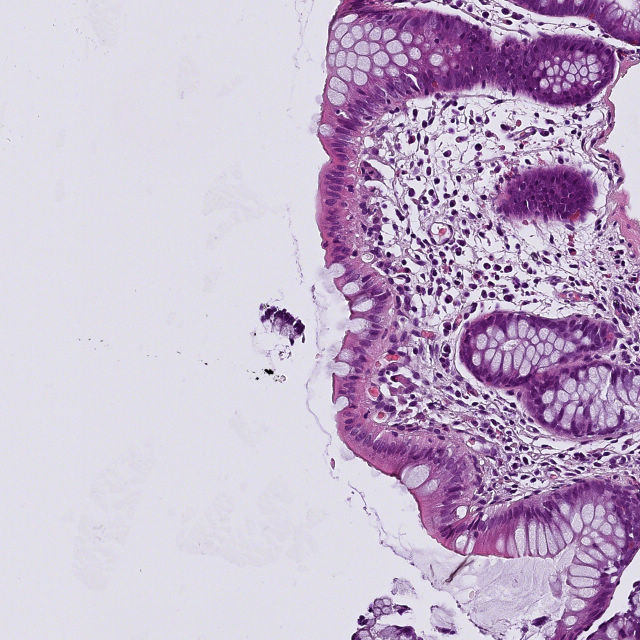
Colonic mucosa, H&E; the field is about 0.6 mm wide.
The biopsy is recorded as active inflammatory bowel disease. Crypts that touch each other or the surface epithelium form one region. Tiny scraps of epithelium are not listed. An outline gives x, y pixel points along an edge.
Epithelium:
(340, 0) (328, 27) (328, 80) (318, 126) (328, 160) (318, 181) (315, 218) (325, 264) (337, 269) (333, 282) (347, 303) (348, 319) (362, 326) (345, 331) (334, 360) (343, 367) (332, 377) (333, 401) (341, 405) (336, 428) (349, 449) (401, 481) (405, 472) (426, 470) (425, 479) (408, 490) (427, 532) (454, 553) (551, 559) (574, 546) (566, 573) (568, 600) (550, 639) (578, 639) (605, 612) (639, 550) (639, 496) (609, 480) (584, 479) (532, 499) (481, 508) (473, 499) (477, 470) (463, 445) (438, 434) (388, 431) (375, 422) (368, 387) (384, 347) (392, 299) (379, 273) (356, 248) (353, 211) (364, 139) (397, 105) (436, 92) (494, 89) (556, 108) (577, 107) (612, 81) (614, 52) (600, 40) (580, 35) (498, 40) (457, 15) (391, 8) (377, 0)
(509, 0) (546, 17) (590, 20) (612, 37) (639, 47) (639, 0) (632, 0) (631, 9) (617, 0)
(595, 187) (586, 175) (571, 167) (525, 171) (507, 184) (497, 212) (506, 219) (535, 225) (580, 221) (593, 207)
(462, 335) (459, 355) (468, 371) (490, 387) (514, 390) (547, 431) (579, 440) (639, 428) (639, 369) (579, 362) (612, 347) (617, 332) (604, 320) (496, 311)
(352, 639) (422, 639) (408, 626) (387, 626) (378, 622) (394, 609) (393, 602) (388, 598) (377, 598) (360, 616) (358, 630)
(639, 582) (630, 594) (627, 611) (605, 621) (586, 639) (639, 639)
Epithelium makes up about 45% of the tissue, in 6 regions, 5 cut by the border.